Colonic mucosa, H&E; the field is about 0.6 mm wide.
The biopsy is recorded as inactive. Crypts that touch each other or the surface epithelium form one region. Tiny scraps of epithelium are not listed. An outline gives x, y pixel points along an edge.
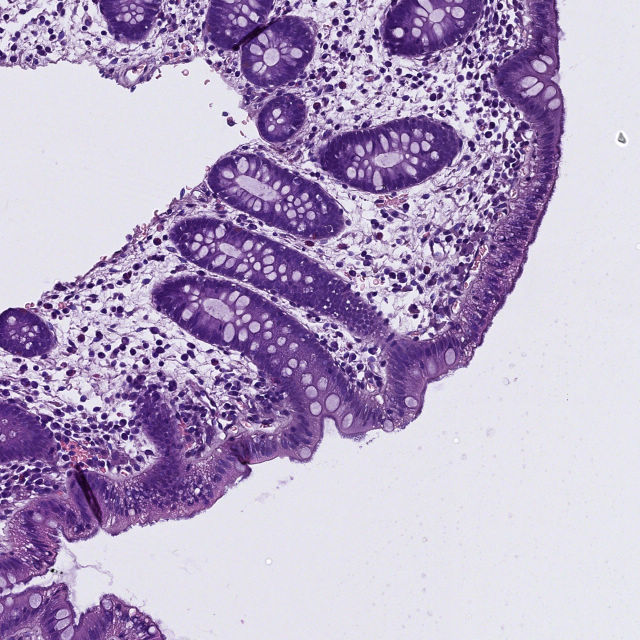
Epithelium makes up about 45% of the tissue, in 10 regions, 6 cut by the border.
Epithelium:
558,0 525,0 526,45 496,76 503,96 532,128 532,167 449,328 433,339 400,338 390,345 387,387 378,399 357,390 310,331 259,294 195,275 158,284 152,291 156,310 195,338 247,357 285,395 287,419 272,431 235,433 204,466 186,467 172,411 159,393 144,394 138,417 155,453 141,475 129,481 80,471 64,501 36,499 15,516 8,530 14,548 0,556 0,639 32,629 44,639 166,639 150,616 115,596 78,612 67,587 31,585 32,577 53,562 61,537 116,534 139,521 204,510 253,465 276,458 310,462 329,423 348,438 406,426 420,414 428,385 470,360 523,274 560,175 566,103
99,7 113,35 124,44 133,44 149,34 163,0 99,0
210,0 206,29 211,41 240,54 241,69 254,85 283,86 311,61 316,41 302,19 267,20 275,0
301,99 287,94 278,96 265,105 257,117 257,129 265,141 282,144 292,140 301,131 307,117 307,109
462,145 447,124 406,117 342,133 320,149 318,161 343,184 382,195 431,180 454,160
384,42 394,54 410,59 441,51 475,27 484,0 403,0 387,15
170,233 179,252 201,268 312,309 373,340 389,330 383,314 347,282 261,233 206,216 182,220
211,169 208,184 222,201 297,238 324,241 344,227 341,210 322,187 260,154 237,152
0,316 0,347 12,355 28,359 39,357 55,345 48,324 30,310 10,308
0,401 0,465 47,456 53,441 46,427 33,414